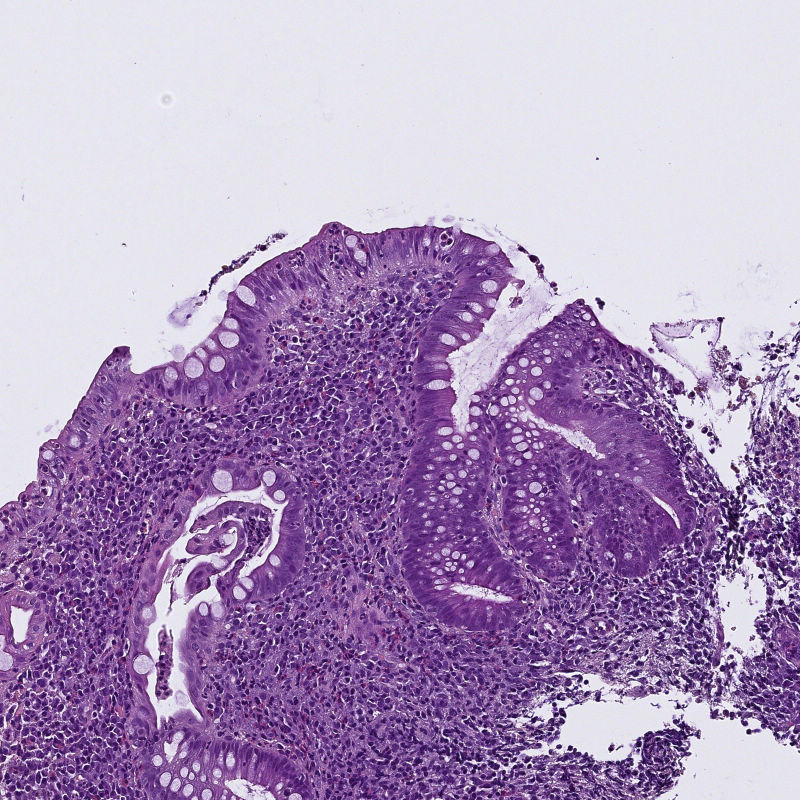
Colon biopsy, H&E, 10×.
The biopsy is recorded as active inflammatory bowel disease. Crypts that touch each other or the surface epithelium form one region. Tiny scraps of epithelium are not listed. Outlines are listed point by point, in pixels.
Epithelium:
(0, 508) (0, 553) (40, 521) (66, 472) (118, 417) (131, 393) (200, 407) (233, 401) (262, 369) (265, 326) (294, 300) (342, 273) (358, 277) (393, 265) (443, 264) (457, 275) (458, 287) (420, 343) (414, 367) (417, 435) (400, 488) (404, 576) (427, 610) (449, 626) (476, 632) (509, 628) (526, 611) (524, 582) (484, 518) (495, 454) (506, 480) (502, 514) (508, 538) (529, 564) (552, 579) (568, 575) (578, 558) (564, 480) (583, 503) (586, 539) (598, 558) (629, 578) (645, 575) (666, 548) (690, 533) (697, 517) (677, 458) (660, 434) (633, 411) (582, 390) (587, 369) (658, 383) (673, 397) (686, 394) (683, 381) (616, 339) (580, 301) (518, 344) (471, 396) (467, 420) (458, 421) (452, 355) (480, 336) (513, 272) (498, 244) (430, 225) (375, 233) (325, 227) (302, 247) (246, 275) (230, 293) (217, 327) (184, 359) (136, 373) (128, 365) (128, 350) (116, 349) (59, 435) (40, 449) (36, 478)
(221, 460) (179, 497) (134, 591) (126, 665) (141, 780) (152, 799) (248, 799) (225, 785) (233, 779) (275, 799) (314, 799) (288, 758) (205, 730) (200, 667) (220, 621) (283, 590) (306, 541) (303, 496) (283, 470); excluding (263, 484) (265, 492) (275, 502) (285, 502) (286, 505) (281, 513) (278, 541) (265, 560) (247, 575) (239, 576) (244, 562) (256, 552) (265, 537) (270, 533) (270, 517) (272, 513) (268, 507) (260, 503) (229, 500) (199, 516) (190, 528) (192, 532) (197, 528) (204, 529) (210, 524) (213, 525) (207, 533) (196, 535) (188, 541) (186, 550) (198, 557) (214, 552) (219, 553) (227, 549) (230, 552) (220, 556) (223, 561) (219, 565) (205, 561) (198, 563) (187, 576) (184, 585) (185, 604) (212, 584) (220, 597) (218, 601) (208, 602) (202, 600) (197, 604) (188, 616) (186, 628) (178, 644) (180, 666) (185, 675) (193, 703) (200, 711) (202, 719) (199, 719) (190, 710) (178, 712) (169, 717) (159, 717) (147, 692) (149, 682) (147, 676) (153, 667) (154, 661) (145, 646) (145, 642) (149, 633) (149, 625) (157, 619) (155, 602) (161, 591) (165, 573) (174, 564) (167, 549) (183, 533) (185, 521) (191, 508) (198, 500) (207, 495) (221, 496) (229, 491) (247, 491)
(35, 593) (22, 591) (0, 599) (0, 689) (27, 671) (45, 640) (49, 616); excluding (13, 608) (21, 609) (25, 612) (31, 612) (27, 623) (25, 638) (21, 642) (17, 642) (14, 637) (14, 628) (11, 621)
Epithelium makes up about 35% of the tissue, in 3 regions, 3 cut by the border.